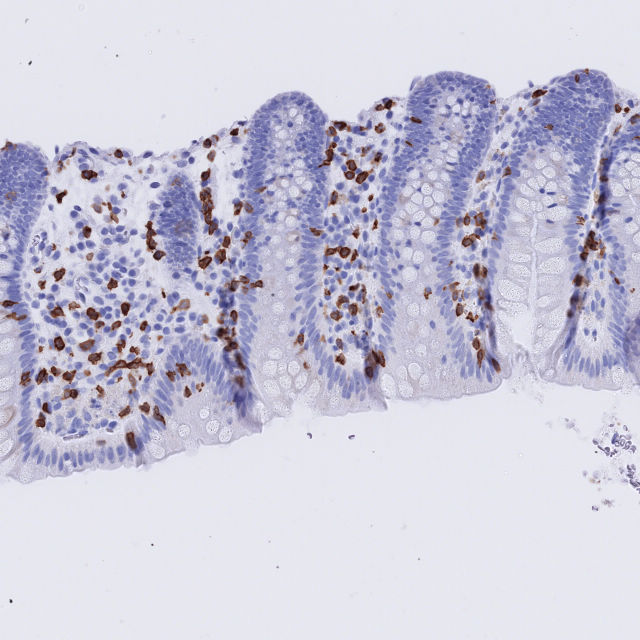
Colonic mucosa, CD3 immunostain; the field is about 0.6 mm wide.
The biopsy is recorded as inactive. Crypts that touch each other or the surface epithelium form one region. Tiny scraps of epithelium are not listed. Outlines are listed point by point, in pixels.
Epithelium:
639,112 598,167 618,108 607,75 575,70 535,109 511,147 482,253 481,343 462,318 456,245 500,99 487,80 458,70 419,80 382,180 372,264 376,340 359,365 332,354 323,324 329,118 301,91 272,97 245,134 236,335 220,347 181,335 143,382 144,401 124,433 79,443 46,438 34,405 42,346 25,271 49,197 50,160 36,146 6,144 0,470 33,482 148,468 262,431 290,415 300,395 323,416 387,410 387,399 488,393 515,370 561,386 639,392; excluding 531,288 536,289 536,298 533,302 535,310 533,315 536,318 532,339 532,346 538,351 536,353 530,353 521,345 514,343 509,334 508,326 503,323 499,317 500,311 513,316 516,313 516,310 513,310 512,307 515,304 526,304 530,297 529,290; excluding 597,167 599,169 598,196 595,215 599,233 607,252 609,315 605,325 605,340 595,346 590,346 583,343 579,338 579,328 587,300 587,291 591,285 589,261 581,239 592,196 592,181
185,174 175,174 157,195 155,230 162,244 161,256 175,280 190,274 200,248 200,196 195,182
Epithelium makes up about 65% of the tissue, in 2 regions, 1 cut by the border.